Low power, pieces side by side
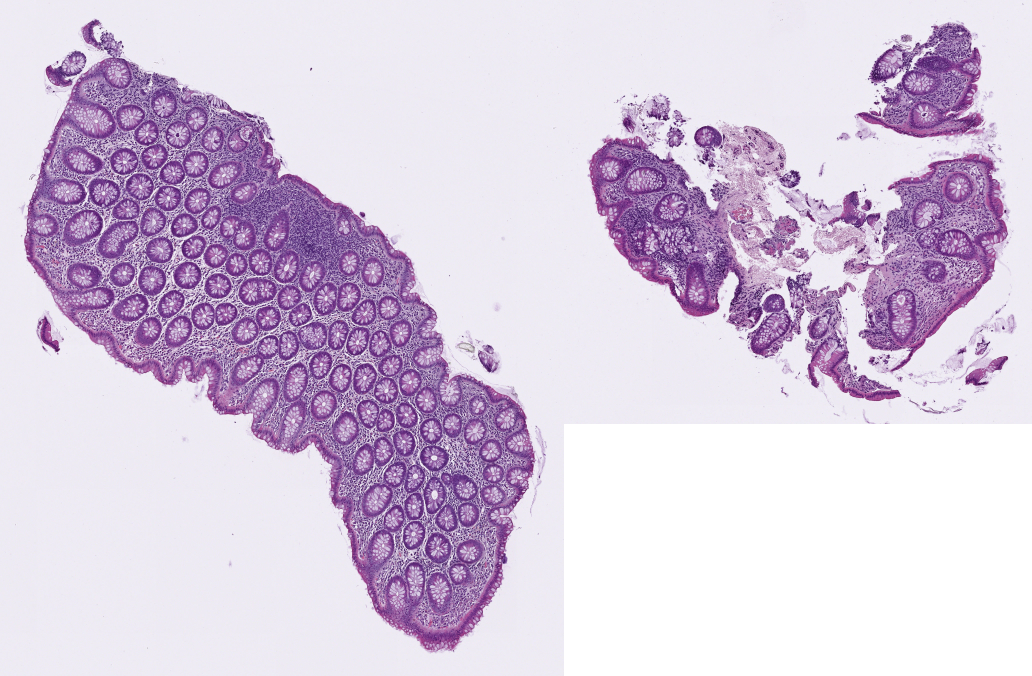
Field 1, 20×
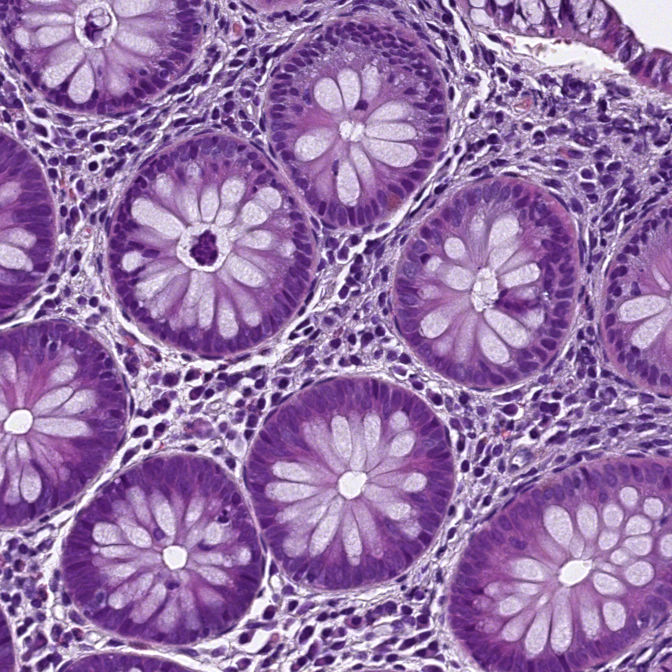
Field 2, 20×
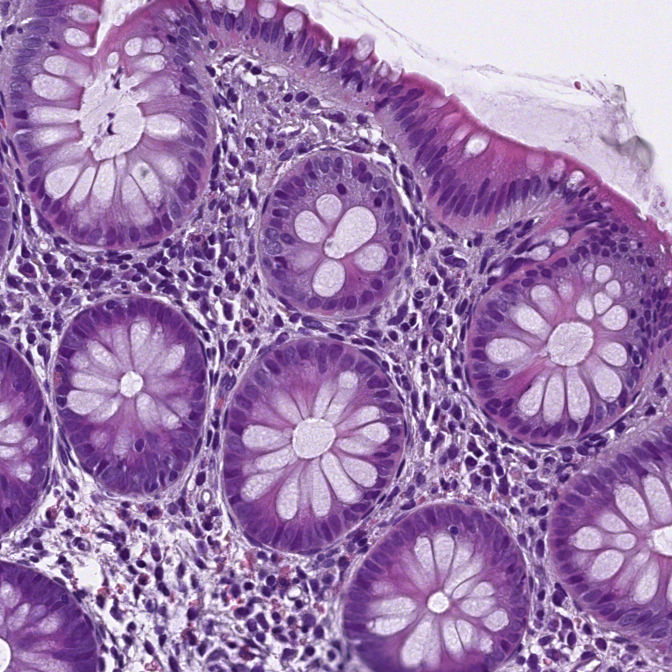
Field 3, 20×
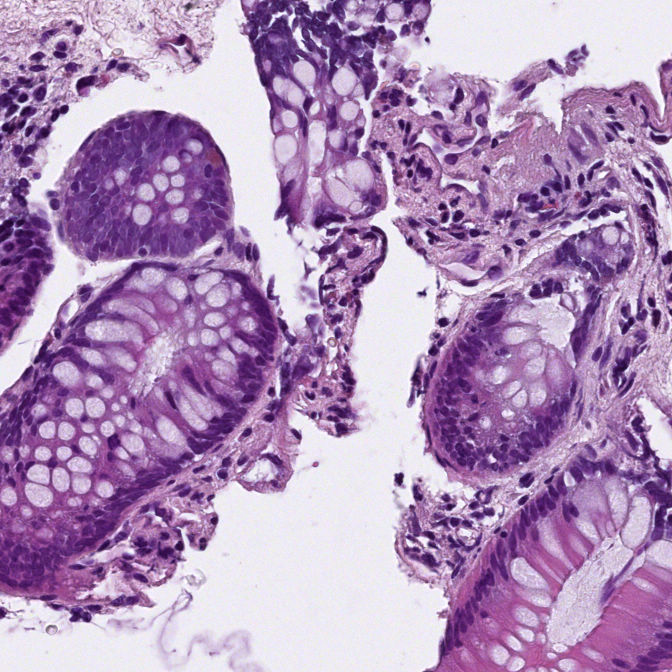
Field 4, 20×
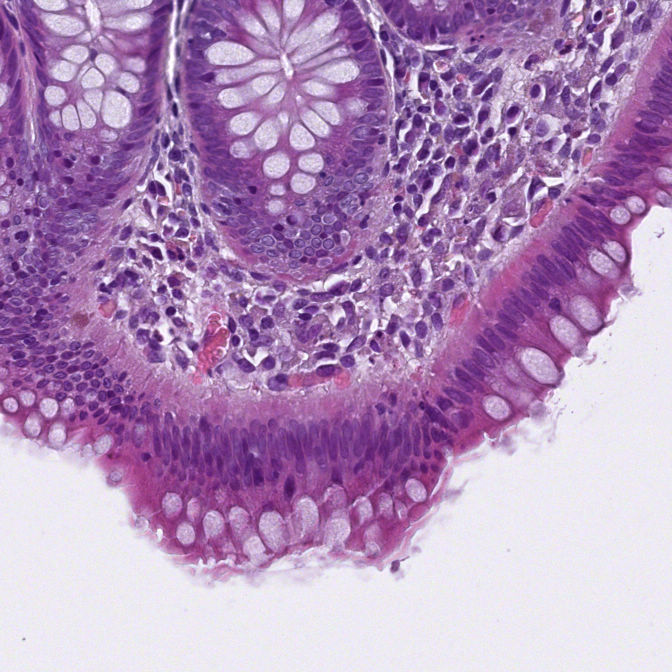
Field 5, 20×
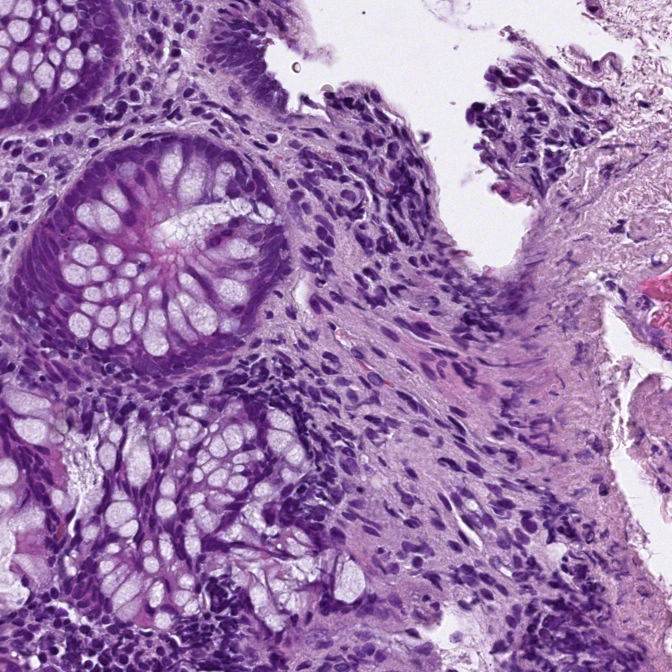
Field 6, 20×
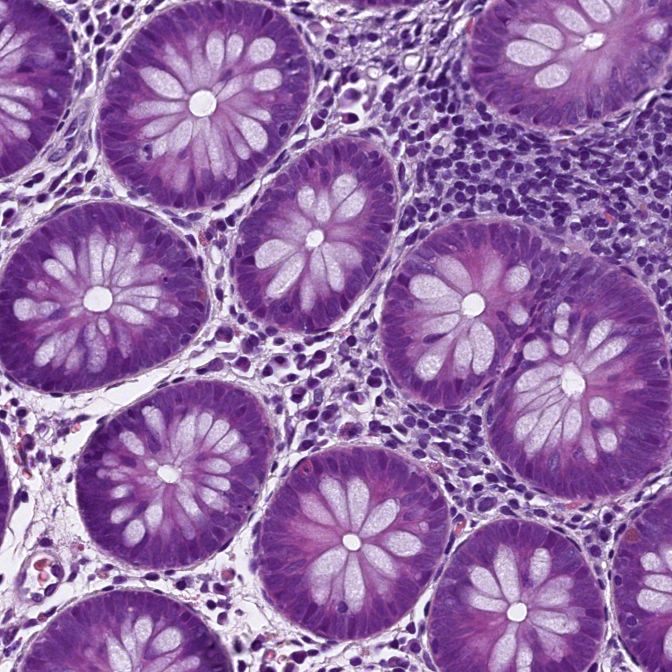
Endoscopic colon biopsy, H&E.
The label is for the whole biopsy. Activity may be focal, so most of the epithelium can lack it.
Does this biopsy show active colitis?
No active colitis: no neutrophils within the epithelium.